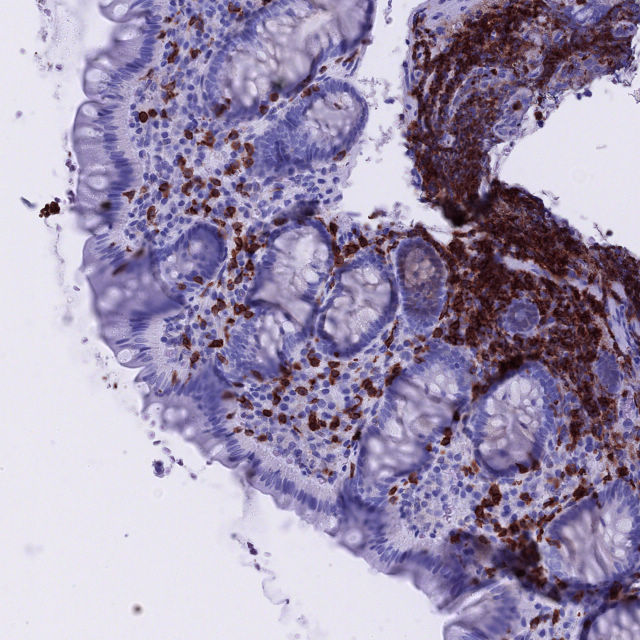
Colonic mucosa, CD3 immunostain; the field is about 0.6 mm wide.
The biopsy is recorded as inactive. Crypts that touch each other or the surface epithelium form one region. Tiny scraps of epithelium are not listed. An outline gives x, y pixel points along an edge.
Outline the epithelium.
99,0 98,9 112,29 108,43 86,58 81,73 85,98 70,132 79,177 70,210 86,236 81,267 98,335 119,365 138,370 133,383 144,418 154,416 160,429 176,433 203,457 229,469 242,486 269,496 276,507 292,511 374,570 408,580 438,612 455,615 444,626 443,639 511,635 520,622 520,600 495,573 494,547 464,531 440,544 411,541 388,498 395,482 427,462 434,442 451,429 467,404 474,375 468,352 434,343 392,378 360,439 355,464 332,489 274,460 236,422 232,383 281,375 313,332 318,292 336,257 335,241 323,221 295,211 270,234 242,317 226,340 224,365 207,362 196,370 177,370 164,359 156,337 159,322 216,274 227,241 221,230 200,222 162,248 133,250 125,243 121,230 138,182 127,107 133,85 158,52 163,4
375,0 268,0 226,36 202,82 216,118 246,121 302,94 251,145 248,163 257,176 304,171 342,158 369,118 359,90 341,79 309,83 324,62 368,39
433,247 423,239 405,241 395,257 397,278 375,253 343,263 317,324 316,346 338,359 360,352 391,321 400,288 410,325 424,329 434,324 447,294 445,269
531,359 510,362 486,383 476,400 473,453 493,479 534,468 560,416 560,386
514,303 506,313 506,323 510,329 513,331 525,331 532,328 537,320 537,312 535,308 524,302
603,352 595,361 594,380 598,387 606,392 612,392 620,386 618,363 613,354
630,484 615,481 553,522 544,552 554,583 584,592 634,576 639,567 639,499
639,595 602,603 584,619 578,639 639,639
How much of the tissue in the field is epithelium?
About 40%.